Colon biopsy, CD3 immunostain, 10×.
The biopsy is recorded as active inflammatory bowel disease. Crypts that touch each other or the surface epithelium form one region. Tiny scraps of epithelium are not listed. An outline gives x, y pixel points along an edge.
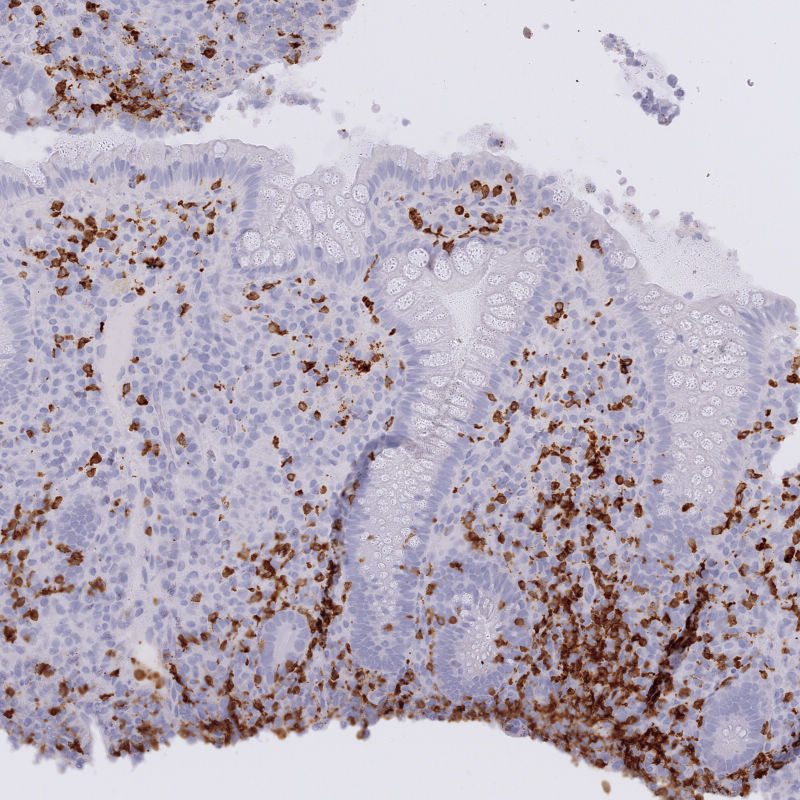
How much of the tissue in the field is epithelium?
About 30%.
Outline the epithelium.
0,63 6,134 125,130 137,139 59,150 28,166 0,157 0,420 30,388 35,333 2,241 5,217 24,201 64,200 82,187 126,190 136,201 236,189 231,275 257,282 303,272 340,284 406,357 399,408 343,527 349,647 359,666 395,673 405,665 434,524 467,449 569,275 596,291 643,352 653,447 643,494 649,519 638,541 644,560 676,565 718,534 767,384 768,343 799,318 787,296 729,286 740,270 737,252 713,250 691,215 660,251 678,254 694,276 705,274 697,295 652,282 629,241 574,195 570,181 496,155 504,142 493,133 485,149 446,158 364,138 352,181 337,162 295,178 286,146 223,137 167,144 185,132 168,114 142,120 118,103 62,102 37,63; excluding 545,224 533,231 507,234 469,231 452,239 434,238 385,226 374,214 374,203 383,192 444,194 475,188 481,183 498,184 507,191 513,206 542,217
626,203 623,206 622,211 625,220 630,225 636,227 642,234 647,234 648,226 643,221 643,215 634,204
88,489 75,491 58,506 54,515 58,541 80,551 86,550 97,539 102,524 102,503
300,612 282,610 263,626 257,643 259,671 271,685 289,673 312,641 312,625
466,543 448,550 432,575 425,607 432,638 427,669 448,698 472,704 489,699 520,663 533,628 518,582
757,674 720,686 701,717 699,752 719,775 746,765 770,733 769,688